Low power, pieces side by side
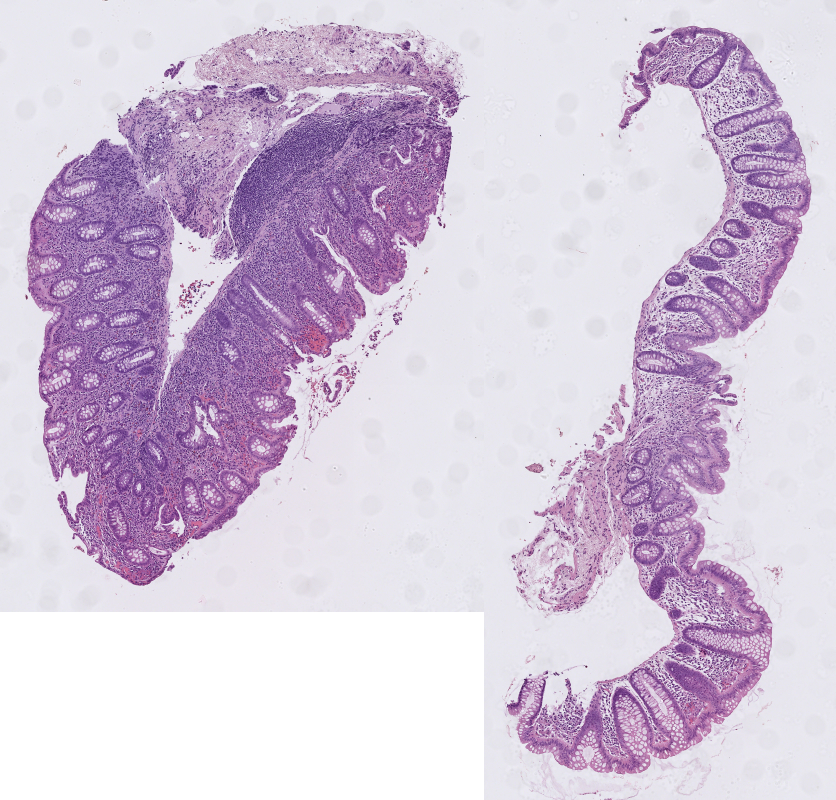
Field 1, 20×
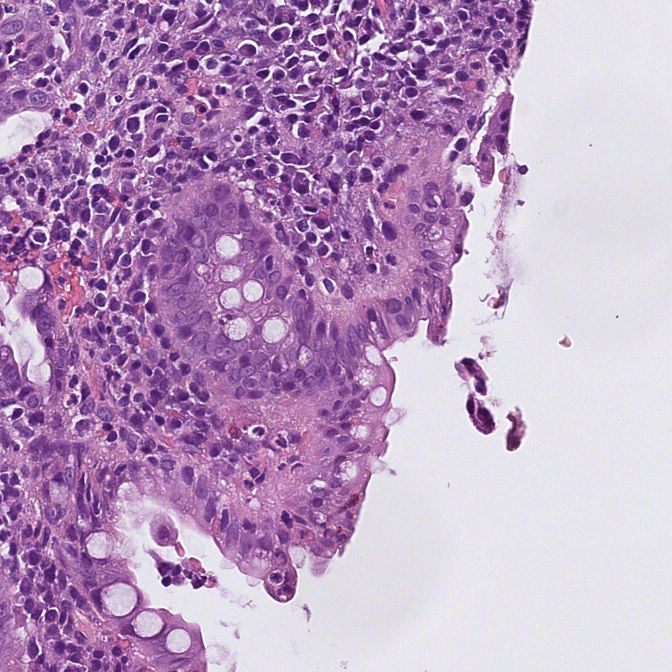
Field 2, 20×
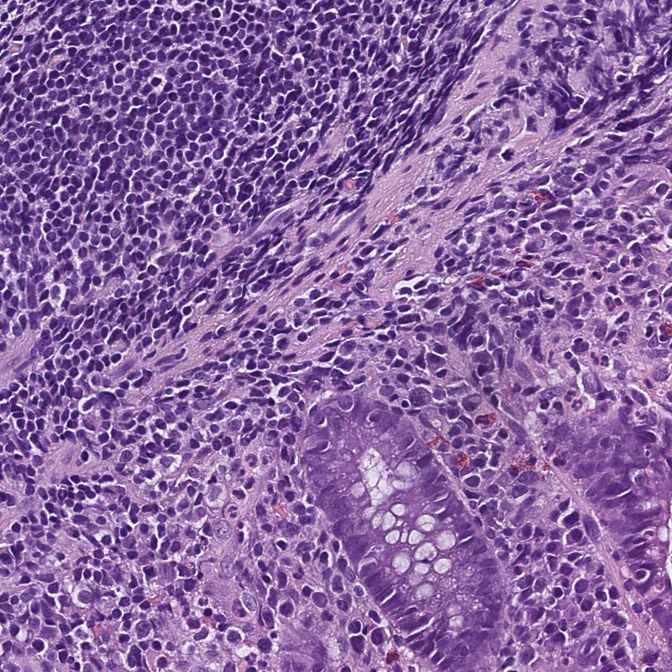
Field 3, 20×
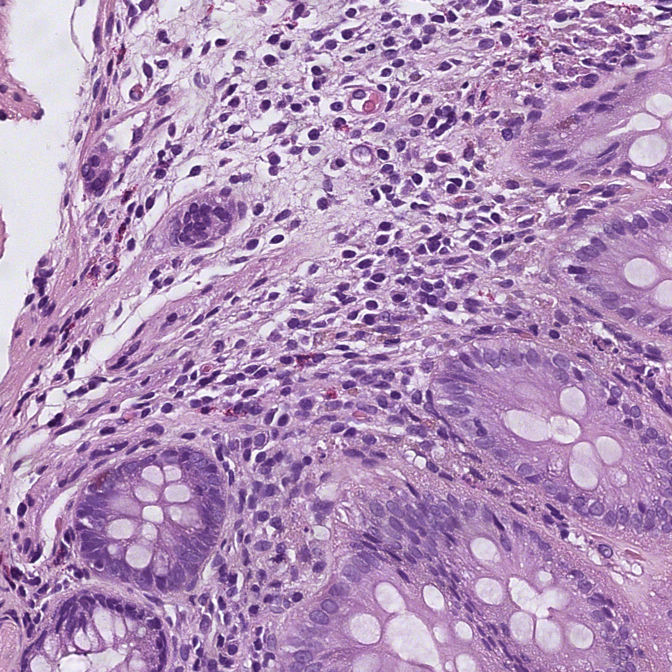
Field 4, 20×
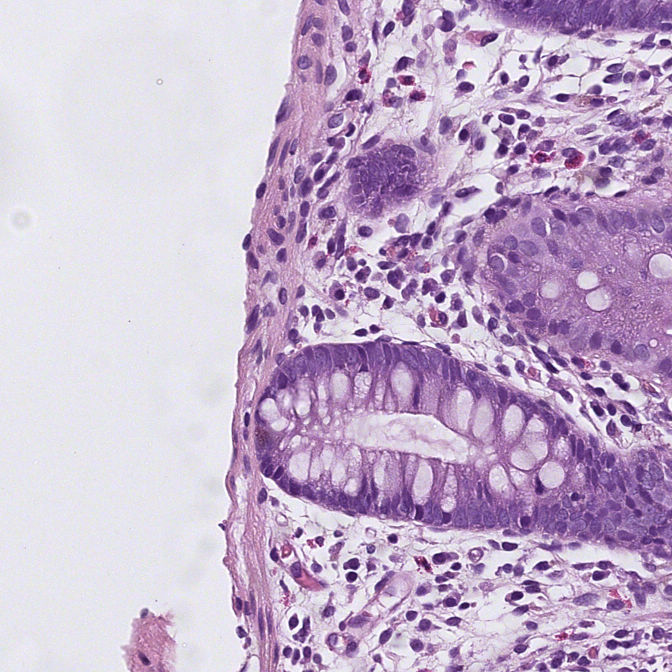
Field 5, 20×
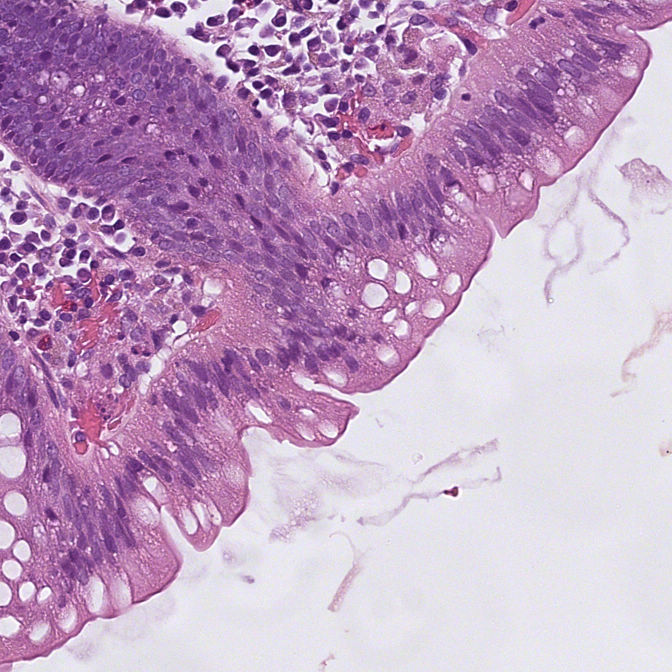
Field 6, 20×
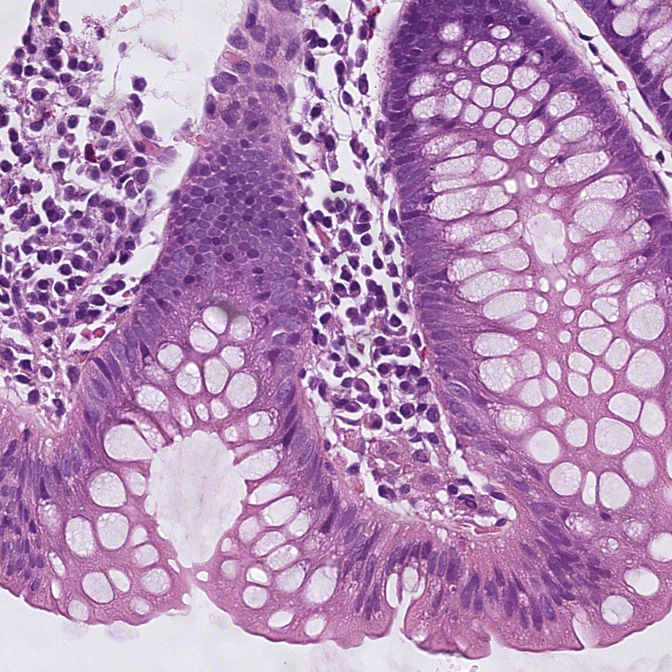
Endoscopic colon biopsy, H&E.
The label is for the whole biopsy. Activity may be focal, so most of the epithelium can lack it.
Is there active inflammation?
Colonic mucosa with active inflammation (intraepithelial neutrophils), in inflammatory bowel disease.